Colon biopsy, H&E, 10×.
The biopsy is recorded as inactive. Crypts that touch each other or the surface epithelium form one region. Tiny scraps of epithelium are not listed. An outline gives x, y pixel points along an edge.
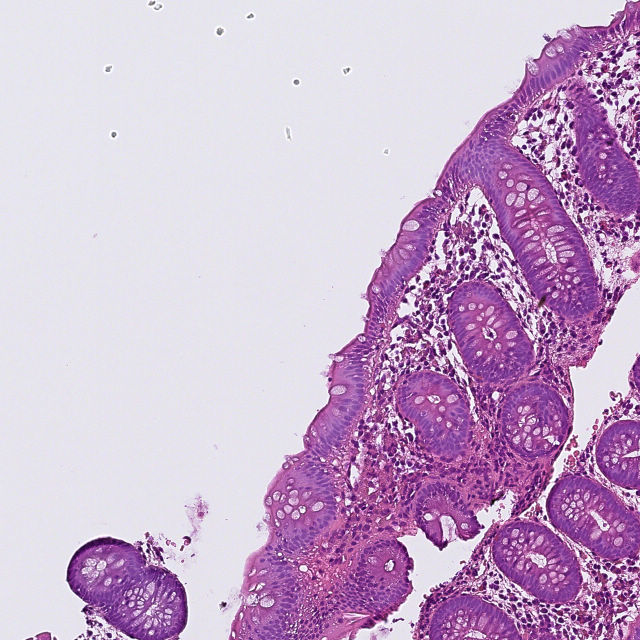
Epithelium:
639,0 628,3 607,25 576,25 550,41 511,97 481,119 451,156 430,195 402,221 367,287 364,328 332,363 328,402 307,430 303,450 288,460 265,498 268,541 246,565 244,603 230,639 343,639 386,621 411,593 414,563 395,537 381,536 367,544 348,568 312,590 307,588 312,579 302,567 305,554 336,520 341,461 368,403 375,349 397,317 406,287 425,266 442,220 467,192 477,188 488,200 502,238 541,303 574,322 599,307 599,280 588,246 551,182 513,137 532,104 592,54 639,32
578,83 573,88 579,173 590,194 607,210 627,216 639,209 638,171 618,142 601,103
408,375 398,388 396,406 415,427 424,448 447,461 467,456 474,422 466,394 434,371
459,286 448,300 448,323 469,372 492,384 522,375 533,362 533,346 507,299 481,281
528,381 506,394 498,425 503,439 519,457 530,462 547,461 562,450 571,434 573,418 558,392 539,381
418,492 413,503 413,517 417,527 433,544 445,547 448,542 442,540 442,515 454,521 455,533 463,540 473,539 479,533 481,526 474,505 459,487 446,481 434,481
555,483 546,511 557,529 604,559 617,561 638,554 639,517 616,494 575,474
619,421 599,439 595,459 611,482 639,490 639,420
72,556 66,574 71,590 116,629 136,639 168,639 185,628 185,589 130,543 102,537
429,629 430,639 523,639 503,610 472,594 452,597 440,606
495,532 491,546 493,560 525,592 550,604 566,603 579,593 584,580 580,563 549,528 516,520
Epithelium makes up about 55% of the tissue, in 11 regions, 6 cut by the border.